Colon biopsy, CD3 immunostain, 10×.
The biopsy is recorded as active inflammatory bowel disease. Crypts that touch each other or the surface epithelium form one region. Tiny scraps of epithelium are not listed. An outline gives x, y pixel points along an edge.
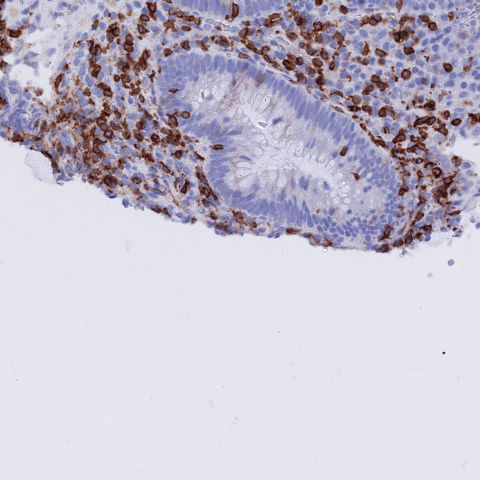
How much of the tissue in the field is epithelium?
About 30%.
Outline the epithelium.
(162, 65) (161, 110) (204, 143) (229, 206) (326, 249) (389, 247) (406, 186) (354, 120) (250, 60) (187, 53); excluding (264, 130) (266, 128) (270, 128) (273, 132) (278, 130) (280, 132) (278, 141) (284, 145) (285, 149) (296, 148) (300, 151) (301, 156) (312, 158) (317, 163) (324, 165) (335, 179) (335, 183) (332, 184) (323, 177) (305, 173) (293, 165) (288, 168) (266, 169) (261, 173) (254, 172) (253, 168) (260, 158) (258, 152) (270, 148) (270, 143) (264, 136)
(170, 0) (184, 10) (227, 22) (275, 12) (292, 0)
(340, 0) (356, 9) (435, 13) (479, 8) (479, 0)